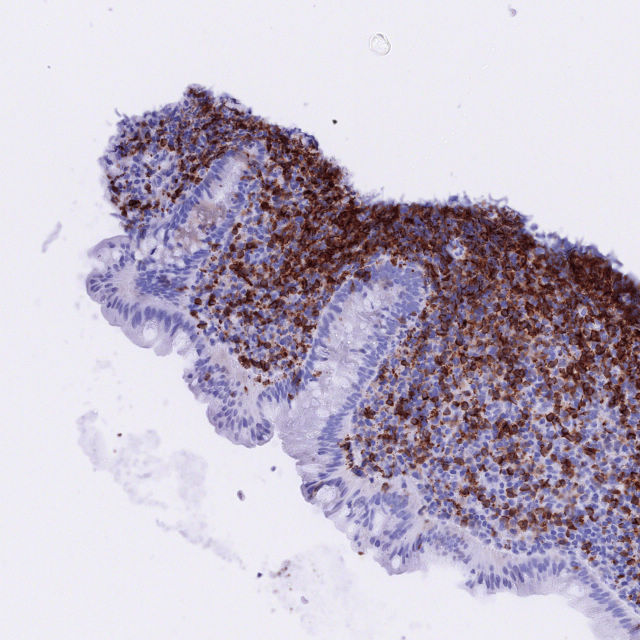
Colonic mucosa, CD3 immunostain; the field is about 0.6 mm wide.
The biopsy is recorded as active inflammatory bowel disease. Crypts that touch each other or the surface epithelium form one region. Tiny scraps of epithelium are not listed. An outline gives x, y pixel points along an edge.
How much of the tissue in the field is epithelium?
About 30%.
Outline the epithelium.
90,252 102,265 93,266 85,287 107,321 159,355 183,340 177,353 195,356 184,380 207,404 215,431 255,447 276,430 296,462 305,500 347,534 359,555 375,549 374,559 390,575 426,571 439,560 458,564 469,575 462,587 473,596 479,588 486,595 570,596 577,586 582,594 569,604 593,620 599,639 639,639 639,619 578,560 519,559 486,548 427,515 404,478 378,478 358,467 348,445 350,416 393,337 417,312 425,283 416,268 389,261 358,271 328,305 303,366 272,377 215,348 184,305 192,273 244,212 251,169 243,148 223,149 170,219 138,225